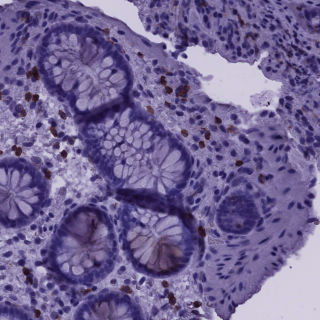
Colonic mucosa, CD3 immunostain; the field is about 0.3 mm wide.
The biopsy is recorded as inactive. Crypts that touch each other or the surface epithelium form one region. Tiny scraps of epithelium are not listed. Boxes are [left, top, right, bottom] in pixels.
Epithelium:
[36, 23, 201, 278]
[0, 158, 49, 229]
[46, 205, 118, 285]
[216, 191, 258, 235]
[0, 303, 36, 319]
[74, 291, 145, 319]
Epithelium makes up about 30% of the tissue, in 6 regions, 3 cut by the border.